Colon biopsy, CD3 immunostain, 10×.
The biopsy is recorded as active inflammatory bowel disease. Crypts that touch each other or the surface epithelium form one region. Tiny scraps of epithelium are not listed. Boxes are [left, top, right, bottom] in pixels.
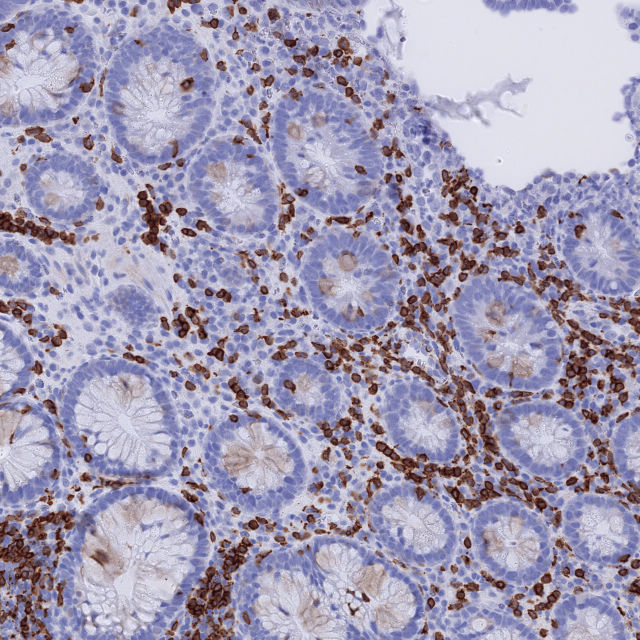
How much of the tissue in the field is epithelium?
About 45%.
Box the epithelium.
[0, 8, 97, 128]
[104, 24, 215, 165]
[272, 90, 382, 216]
[278, 0, 371, 12]
[423, 97, 466, 111]
[481, 0, 575, 15]
[615, 3, 639, 44]
[0, 240, 44, 295]
[24, 154, 107, 223]
[189, 138, 279, 236]
[302, 230, 399, 330]
[562, 204, 639, 296]
[0, 322, 61, 505]
[61, 360, 180, 481]
[112, 286, 156, 327]
[274, 357, 342, 423]
[385, 382, 460, 463]
[454, 276, 562, 390]
[57, 486, 210, 639]
[203, 412, 307, 513]
[369, 484, 457, 564]
[473, 502, 551, 584]
[498, 402, 587, 477]
[564, 495, 639, 566]
[613, 413, 639, 493]
[238, 536, 425, 639]
[452, 602, 541, 639]
[552, 597, 629, 639]